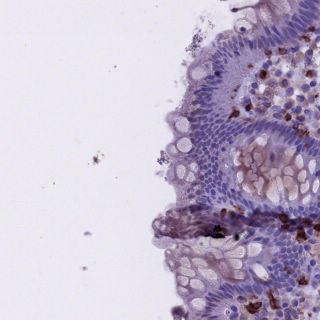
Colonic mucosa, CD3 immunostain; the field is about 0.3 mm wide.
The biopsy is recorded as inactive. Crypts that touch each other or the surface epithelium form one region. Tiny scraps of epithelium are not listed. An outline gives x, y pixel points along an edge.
Epithelium:
319,0 245,5 187,70 181,105 167,118 176,201 151,224 186,319 227,319 229,304 291,291 306,272 296,241 270,219 319,223 319,139 245,116 236,100 261,60 317,32
Epithelium makes up about 75% of the tissue, in 1 region, 1 cut by the border.